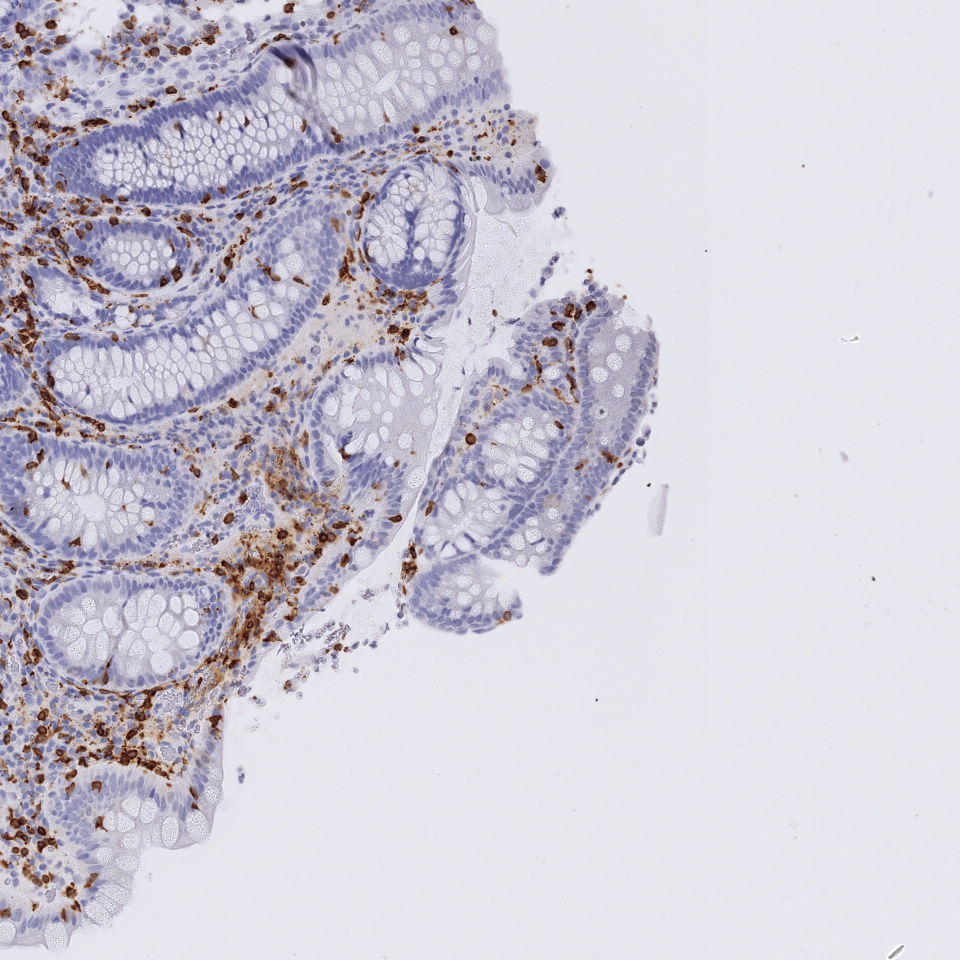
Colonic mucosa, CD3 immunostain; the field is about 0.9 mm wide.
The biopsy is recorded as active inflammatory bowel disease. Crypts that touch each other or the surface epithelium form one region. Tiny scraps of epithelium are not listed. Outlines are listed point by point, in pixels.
Epithelium makes up about 60% of the tissue, in 9 regions, 5 cut by the border.
Epithelium:
0,34 24,22 51,0 0,0
103,51 99,47 79,49 69,45 38,56 13,80 10,98 20,104 43,95 66,79 94,68 103,58
497,28 474,0 404,0 341,37 273,45 222,89 75,138 48,181 102,203 200,208 315,160 394,145 510,93
546,151 504,163 420,154 394,168 360,226 361,253 374,279 406,292 436,291 412,340 346,359 318,394 308,422 313,468 326,500 342,508 367,504 374,524 319,565 291,610 245,651 244,669 207,709 186,779 174,784 109,765 49,802 79,866 81,889 43,908 0,888 1,949 53,950 79,929 109,924 130,901 147,843 177,850 208,838 223,800 229,700 255,678 264,657 280,652 375,561 415,504 412,545 429,565 412,583 408,605 430,628 465,633 523,617 519,594 506,600 487,594 492,586 482,557 534,563 543,577 559,569 649,411 659,370 656,333 626,324 626,298 591,283 589,320 575,353 576,384 554,325 560,301 545,299 514,324 507,359 492,356 469,374 459,364 462,379 450,386 439,428 443,387 436,380 450,346 432,334 462,316 476,281 472,256 480,210 525,217 537,208 556,174
341,206 318,198 287,212 196,309 189,295 114,302 56,264 29,264 21,278 31,300 83,330 34,351 44,384 77,414 119,426 218,401 266,371 330,300 347,227
65,239 67,249 77,263 99,280 126,293 161,289 178,281 191,267 192,250 188,241 161,223 138,219 94,220 81,224
0,342 0,408 19,400 28,389 28,381 18,368 13,351
0,436 1,509 34,545 67,559 147,555 185,524 200,494 166,447 109,449 24,429; excluding 76,498 96,496 103,503 104,506 103,516 100,519 92,520 86,514 82,512 78,505
228,595 205,577 179,573 82,578 45,602 37,634 58,667 76,678 113,689 148,688 196,666 219,638; excluding 146,628 156,628 158,632 157,636 162,636 167,641 166,643 162,643 162,650 172,658 172,664 165,672 157,671 152,665 152,659 156,652 150,649 149,644 152,641 156,642 156,638 145,638 143,636 143,630